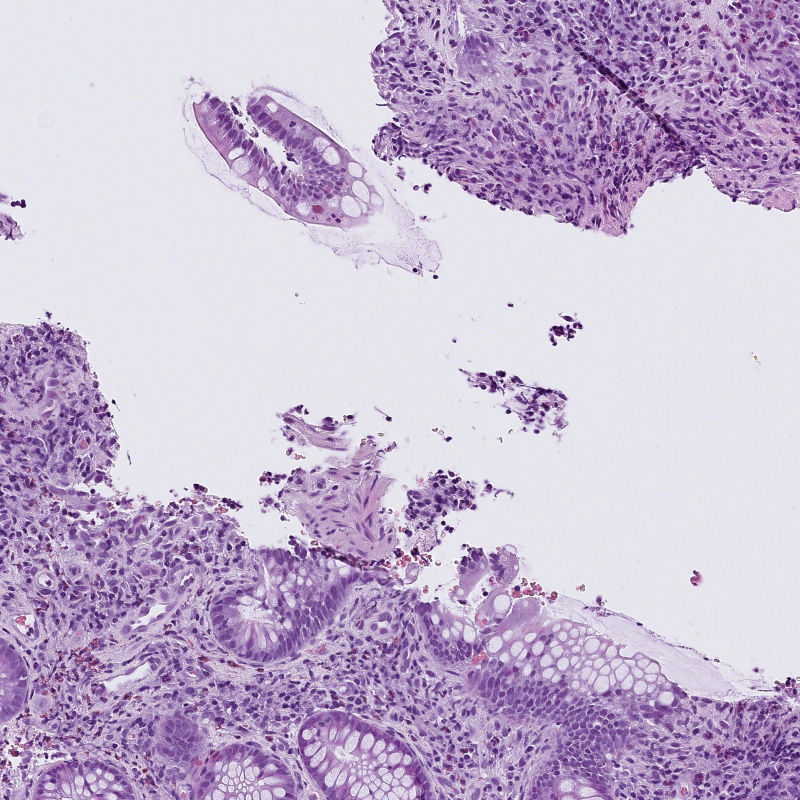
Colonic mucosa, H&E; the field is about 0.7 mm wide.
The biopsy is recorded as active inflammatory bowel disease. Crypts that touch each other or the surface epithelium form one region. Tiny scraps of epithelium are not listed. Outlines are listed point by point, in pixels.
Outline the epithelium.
(195, 105) (203, 133) (237, 176) (299, 221) (345, 231) (367, 224) (378, 209) (374, 198) (379, 193) (365, 180) (366, 169) (326, 133) (267, 94) (251, 95) (247, 111) (300, 164) (298, 172) (269, 158) (217, 97) (205, 96)
(484, 32) (472, 33) (453, 45) (454, 61) (459, 74) (463, 77) (479, 78) (494, 70) (499, 44)
(0, 636) (0, 723) (9, 721) (23, 708) (28, 697) (29, 679) (22, 657) (7, 640)
(683, 697) (676, 683) (622, 655) (607, 637) (583, 632) (570, 618) (551, 619) (532, 595) (515, 597) (510, 587) (520, 561) (504, 546) (488, 554) (470, 547) (448, 596) (463, 608) (488, 577) (471, 621) (439, 601) (420, 600) (410, 586) (423, 569) (409, 563) (404, 577) (360, 571) (353, 556) (331, 547) (260, 550) (251, 583) (215, 600) (210, 612) (223, 647) (267, 665) (313, 644) (358, 587) (376, 582) (418, 614) (423, 648) (437, 665) (467, 669) (466, 689) (488, 712) (547, 737) (526, 799) (614, 799) (613, 768) (644, 739) (635, 724) (659, 723)
(135, 788) (121, 768) (107, 761) (89, 759) (60, 761) (52, 764) (41, 773) (32, 799) (138, 799)
(161, 726) (157, 751) (194, 783) (194, 799) (297, 799) (288, 768) (257, 745) (234, 743) (205, 760) (196, 723) (175, 714)
(298, 733) (300, 758) (326, 799) (436, 799) (407, 743) (349, 713) (319, 713)
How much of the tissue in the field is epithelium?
About 25%.